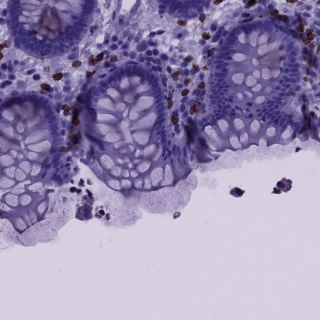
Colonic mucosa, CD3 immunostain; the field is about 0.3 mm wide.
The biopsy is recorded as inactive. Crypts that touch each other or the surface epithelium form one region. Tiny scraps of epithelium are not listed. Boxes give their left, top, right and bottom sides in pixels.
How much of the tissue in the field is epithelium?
About 60%.
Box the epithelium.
left=0, top=92, right=82, bottom=233
left=8, top=0, right=98, bottom=60
left=81, top=17, right=319, bottom=203
left=154, top=0, right=214, bottom=18